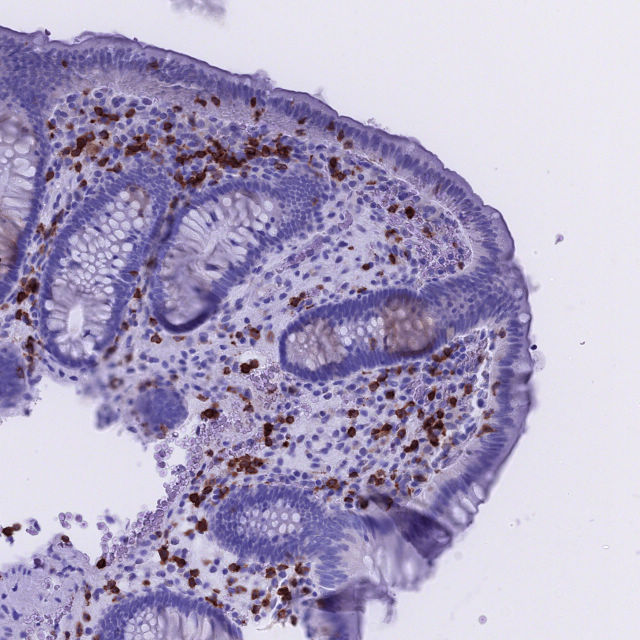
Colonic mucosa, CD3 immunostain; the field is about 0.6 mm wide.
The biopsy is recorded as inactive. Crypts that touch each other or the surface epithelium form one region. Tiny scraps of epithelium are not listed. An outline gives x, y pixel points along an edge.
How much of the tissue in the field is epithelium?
About 45%.
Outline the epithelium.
0,25 0,308 18,280 43,210 49,115 64,94 102,85 270,120 288,133 343,146 391,169 451,210 473,249 465,273 421,290 390,287 317,307 277,342 284,370 323,382 421,358 456,336 494,328 498,348 486,421 457,466 435,480 422,507 330,512 309,490 261,486 234,494 211,520 218,544 237,557 314,564 319,595 300,606 307,639 362,639 366,605 379,598 387,604 392,589 412,591 428,581 439,557 473,524 535,411 533,285 517,262 506,220 416,139 341,116 322,100 264,75 216,69 119,35 61,47
169,0 175,12 182,13 188,10 192,14 221,25 223,16 227,12 226,0
328,175 299,162 277,181 227,181 189,199 163,232 171,181 162,167 139,159 86,199 55,241 39,298 46,348 70,369 110,357 143,266 154,318 166,330 213,321 259,262 313,229 329,199
3,345 0,347 0,405 13,407 25,389 24,361 15,348
146,386 141,390 135,406 140,427 151,437 162,437 176,431 188,415 184,396 174,386
95,639 243,639 215,605 170,591 148,593 109,608